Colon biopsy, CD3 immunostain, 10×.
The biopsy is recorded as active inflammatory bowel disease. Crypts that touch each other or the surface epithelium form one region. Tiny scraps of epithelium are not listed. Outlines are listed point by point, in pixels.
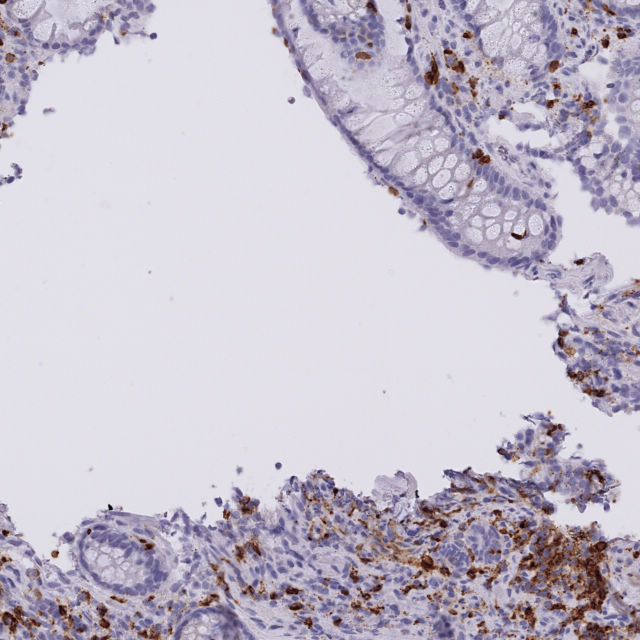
Epithelium:
0,0 8,20 36,52 60,57 94,54 106,32 116,31 127,39 142,18 156,11 153,0
266,0 327,121 450,252 499,271 545,264 563,219 465,138 412,44 390,45 377,0
448,0 514,101 549,108 556,75 570,58 551,0
639,42 618,49 608,68 603,100 617,135 612,137 600,127 585,128 565,153 582,190 591,197 592,210 621,217 628,227 639,229
591,0 596,8 610,16 639,21 639,0
639,300 631,302 629,305 631,311 621,316 621,322 626,330 639,342
81,533 76,542 77,562 101,590 120,598 145,598 161,590 170,579 170,563 152,542 134,539 103,522 96,522
260,639 232,608 221,603 188,611 172,639
439,547 442,557 455,565 489,567 504,556 498,533 482,523 468,524 453,539
Epithelium makes up about 35% of the tissue, in 9 regions, 7 cut by the border.